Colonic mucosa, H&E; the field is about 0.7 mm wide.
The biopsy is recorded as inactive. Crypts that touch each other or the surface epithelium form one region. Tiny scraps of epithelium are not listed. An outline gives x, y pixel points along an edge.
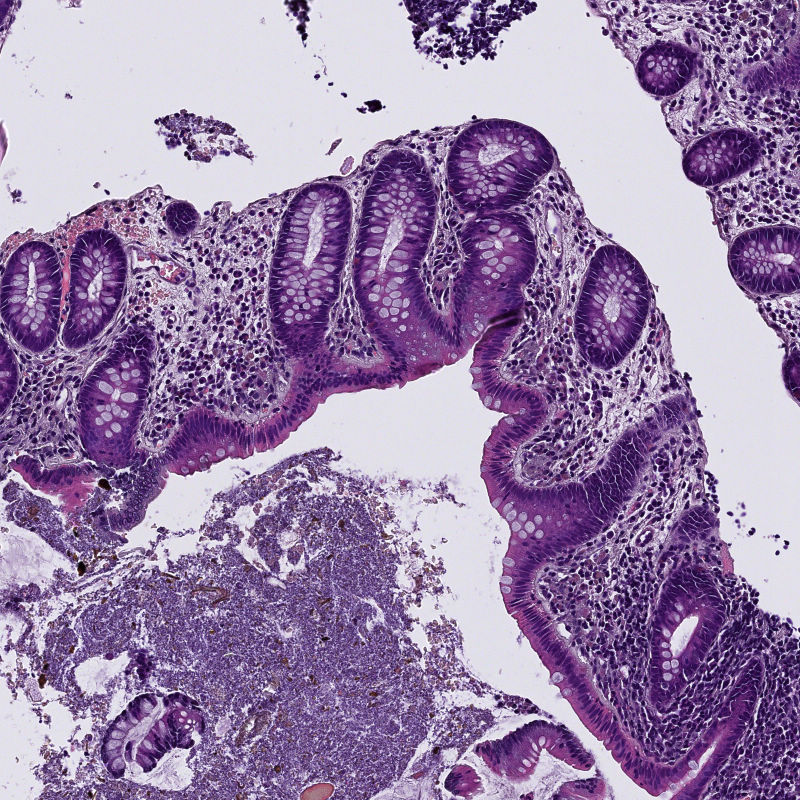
Epithelium makes up about 35% of the tissue, in 15 regions, 8 cut by the border.
Epithelium:
(14, 461) (14, 470) (31, 487) (73, 507) (86, 498) (98, 477) (129, 469) (133, 482) (124, 501) (95, 514) (96, 538) (111, 542) (145, 518) (171, 474) (188, 476) (227, 459) (275, 449) (332, 395) (401, 386) (471, 352) (473, 387) (482, 402) (501, 415) (485, 443) (480, 466) (490, 502) (510, 530) (501, 598) (552, 683) (622, 771) (653, 796) (672, 792) (670, 799) (700, 799) (740, 742) (763, 690) (762, 663) (752, 659) (693, 748) (674, 764) (654, 762) (623, 730) (588, 668) (537, 596) (541, 569) (610, 525) (638, 488) (656, 445) (691, 410) (682, 396) (654, 406) (623, 433) (605, 462) (579, 482) (534, 487) (518, 478) (517, 451) (548, 415) (539, 392) (511, 382) (502, 372) (524, 317) (524, 287) (538, 260) (536, 237) (518, 208) (552, 169) (555, 152) (540, 132) (513, 120) (479, 121) (449, 152) (448, 188) (471, 216) (461, 234) (464, 262) (446, 315) (433, 306) (422, 280) (438, 216) (437, 190) (423, 159) (410, 151) (394, 151) (380, 162) (365, 193) (352, 266) (355, 296) (379, 347) (377, 361) (347, 362) (325, 344) (347, 260) (353, 206) (340, 186) (312, 183) (296, 195) (283, 216) (270, 266) (270, 323) (292, 366) (290, 387) (272, 416) (244, 423) (199, 408) (180, 421) (159, 452) (139, 446) (137, 432) (151, 390) (156, 344) (146, 329) (133, 326) (91, 372) (77, 396) (81, 442) (94, 461) (47, 465) (29, 455)
(658, 41) (644, 50) (636, 66) (636, 75) (646, 92) (655, 96) (671, 96) (692, 80) (699, 57) (680, 43)
(799, 29) (790, 46) (779, 57) (746, 73) (742, 83) (747, 92) (764, 96) (786, 90) (799, 90)
(118, 236) (97, 227) (74, 242) (69, 256) (69, 316) (63, 327) (64, 273) (55, 250) (43, 241) (29, 241) (12, 255) (0, 284) (0, 312) (21, 346) (39, 353) (61, 335) (65, 344) (76, 350) (107, 327) (121, 306) (129, 275) (128, 257)
(178, 201) (171, 204) (167, 209) (165, 223) (174, 235) (184, 237) (189, 235) (197, 227) (200, 217) (191, 204) (186, 201)
(618, 245) (602, 247) (592, 259) (574, 314) (581, 354) (607, 371) (637, 345) (653, 297) (639, 262)
(759, 140) (740, 128) (718, 130) (689, 149) (682, 168) (688, 179) (703, 187) (721, 185) (760, 162) (763, 151)
(740, 235) (728, 253) (728, 266) (737, 283) (764, 296) (799, 292) (798, 228) (774, 225)
(0, 333) (0, 417) (8, 409) (20, 378) (15, 356)
(797, 350) (784, 363) (782, 377) (791, 395) (799, 400) (799, 350)
(708, 505) (694, 506) (678, 519) (671, 530) (663, 554) (665, 558) (678, 556) (696, 545) (707, 542) (713, 536) (718, 526) (718, 519)
(697, 564) (683, 563) (669, 576) (650, 622) (649, 697) (659, 708) (690, 682) (726, 618) (715, 584); excluding (696, 617) (697, 623) (690, 634) (686, 634) (681, 641) (680, 647) (677, 650) (673, 651) (671, 640) (677, 628) (685, 619)
(198, 703) (182, 693) (137, 697) (108, 724) (100, 739) (100, 757) (107, 771) (118, 779) (135, 767) (149, 772) (173, 750) (192, 747) (195, 737) (203, 737) (207, 731) (206, 715)
(461, 764) (456, 766) (448, 776) (446, 787) (453, 796) (461, 799) (470, 799) (478, 791) (481, 783) (477, 773) (471, 766)
(474, 749) (476, 757) (489, 770) (513, 781) (529, 778) (544, 753) (578, 771) (587, 772) (592, 769) (594, 772) (590, 776) (565, 782) (550, 799) (606, 798) (606, 781) (594, 756) (561, 723) (535, 720) (501, 739) (488, 740)